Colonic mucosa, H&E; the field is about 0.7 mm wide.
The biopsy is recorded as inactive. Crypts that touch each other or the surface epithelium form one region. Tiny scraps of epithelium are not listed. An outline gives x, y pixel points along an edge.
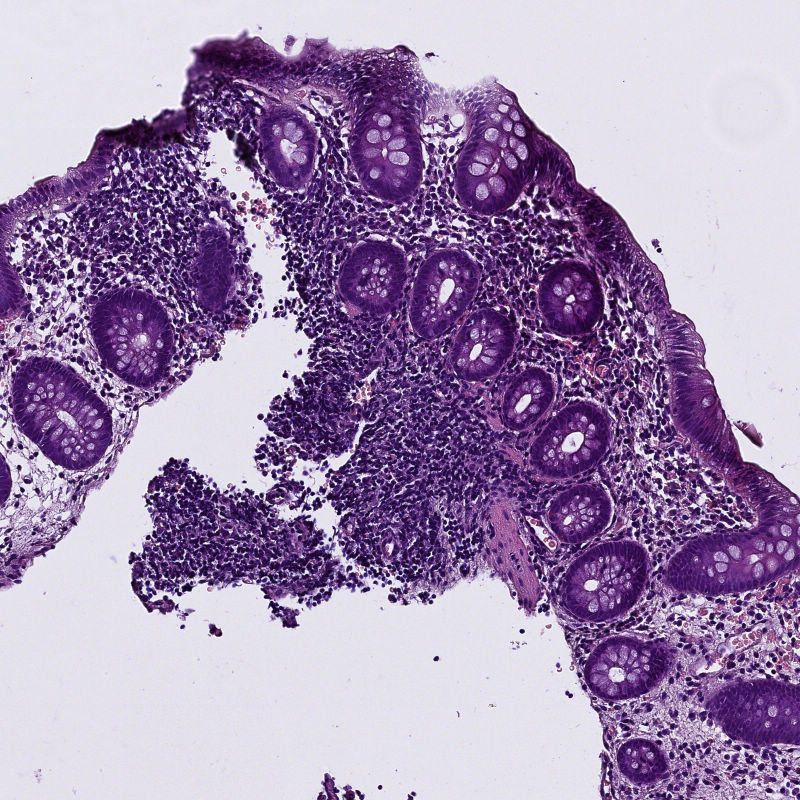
Epithelium:
206,47 206,66 266,89 315,87 336,95 351,114 354,167 363,184 383,199 405,200 419,186 425,165 419,118 427,112 460,114 464,119 466,144 455,181 465,207 493,215 512,205 525,188 544,189 568,206 594,252 614,266 654,317 677,427 758,518 751,529 694,538 669,563 666,585 683,594 716,597 747,592 786,575 799,576 799,497 773,474 743,458 706,368 706,349 694,323 672,307 662,273 626,222 577,180 568,154 536,125 514,91 494,76 465,89 447,90 425,76 419,57 405,44 338,49 327,38 312,39 296,56 285,56 258,38 218,40
273,105 260,119 261,150 274,178 282,186 297,188 314,168 318,139 299,111 288,105
124,130 102,131 86,160 62,176 50,176 38,181 24,193 0,205 1,318 16,316 22,310 26,299 25,290 8,258 8,243 15,228 35,213 52,210 69,200 82,197 108,174 116,148 123,141
219,226 209,226 201,233 194,272 199,300 211,309 224,302 233,282 232,247
369,241 359,246 341,268 339,289 355,308 381,316 390,312 401,297 407,262 392,244
459,250 437,252 421,267 417,276 410,318 414,328 426,339 433,339 452,326 463,315 476,292 480,275 477,267
31,358 12,383 19,428 57,465 71,471 93,467 113,438 109,408 71,368 47,357
114,287 93,308 90,331 112,372 125,383 150,388 169,372 175,348 173,327 154,297
492,309 483,309 468,318 450,353 453,369 470,382 496,374 515,345 518,333 515,323
539,368 529,368 515,376 505,393 501,418 513,429 523,430 533,426 548,411 553,401 552,379
574,261 556,265 539,289 539,305 547,323 556,333 567,337 586,333 592,328 605,305 597,275 584,264
0,451 0,507 9,498 13,486 7,463
606,412 590,402 577,402 561,411 531,449 531,463 547,478 564,479 595,466 612,437
595,486 576,486 553,502 548,522 561,540 570,544 582,543 598,535 609,522 611,503 605,492
644,548 631,541 611,541 578,558 561,584 562,599 569,611 590,622 603,622 626,613 644,592 649,578 649,558
671,648 660,641 613,637 589,657 584,680 592,693 609,703 640,697 664,682 675,660
629,740 616,755 618,767 626,778 639,785 650,785 662,780 669,767 664,752 650,740
705,703 708,717 734,740 758,747 799,746 799,683 738,679 716,690
Epithelium makes up about 30% of the tissue, in 18 regions, 4 cut by the border.